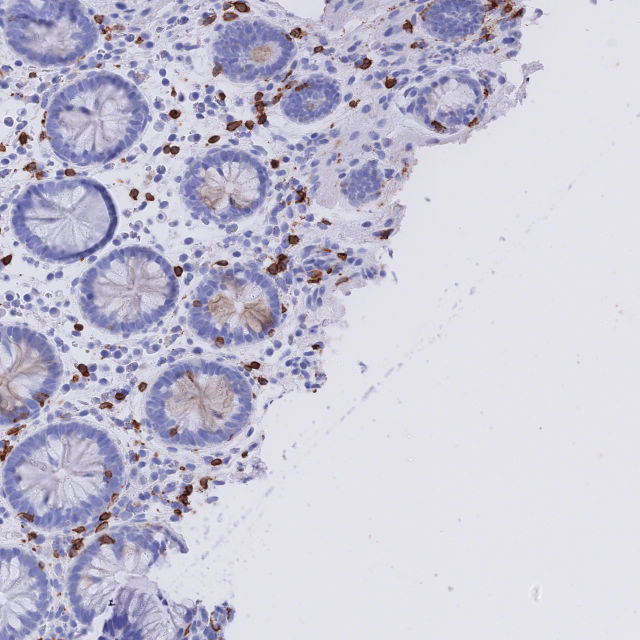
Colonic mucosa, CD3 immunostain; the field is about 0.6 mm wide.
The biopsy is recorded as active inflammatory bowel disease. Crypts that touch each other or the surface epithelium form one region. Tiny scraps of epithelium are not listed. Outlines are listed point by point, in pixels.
Epithelium:
7,13 7,42 15,53 41,67 62,67 80,60 98,38 96,26 77,0 14,0
134,85 120,76 91,74 61,91 46,114 44,130 56,155 72,163 93,165 114,160 131,148 148,117 148,105
227,25 212,46 214,70 234,83 270,79 294,56 291,37 274,25 256,19
334,81 326,77 312,77 298,85 282,104 286,117 295,123 308,125 330,115 342,99
479,81 462,71 451,71 417,91 408,111 418,122 438,132 472,125 485,106
422,12 425,30 442,41 463,40 473,35 485,18 485,7 478,0 437,0
99,182 71,179 30,186 13,202 16,236 29,251 53,263 70,263 101,250 115,233 118,210
150,248 115,250 86,272 79,289 79,307 93,326 111,334 138,334 175,308 179,295 175,270
257,158 227,149 194,160 181,186 183,202 192,215 204,222 228,223 254,214 265,204 270,186 268,170
375,164 357,169 340,185 341,195 351,206 367,206 383,196 385,179
18,325 0,325 0,427 34,417 63,378 63,365 52,345
163,372 145,398 147,424 165,443 218,446 234,440 250,421 253,391 236,370 189,360
254,265 214,271 197,289 189,323 200,338 219,348 246,347 267,339 278,328 285,309 282,298
98,427 80,422 49,426 13,452 2,473 3,492 26,523 43,530 72,527 115,501 123,486 125,462 110,436
0,547 0,639 25,639 50,606 50,580 33,555 18,547
186,542 161,523 116,525 97,536 68,571 67,596 77,621 93,628 107,613 101,631 112,639 186,639 197,605 167,600 148,576 167,562 169,550 187,554
Epithelium makes up about 40% of the tissue, in 16 regions, 5 cut by the border.